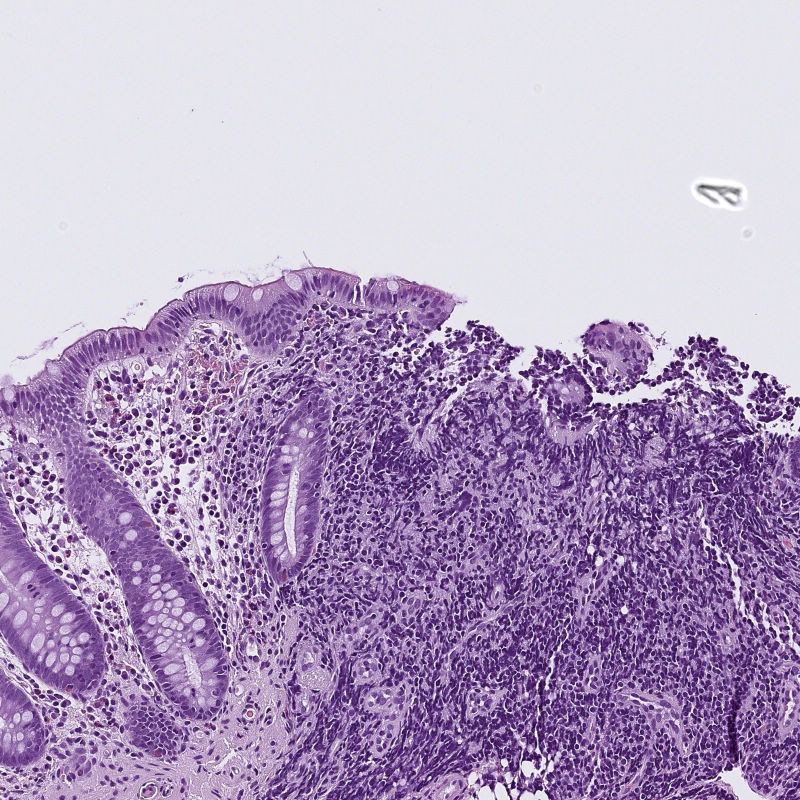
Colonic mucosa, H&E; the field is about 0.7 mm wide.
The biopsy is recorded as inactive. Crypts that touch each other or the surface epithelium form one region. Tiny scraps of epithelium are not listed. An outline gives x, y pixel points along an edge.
Epithelium:
451,294 401,278 371,278 362,284 356,275 314,266 293,270 267,284 209,284 173,300 143,328 124,326 91,332 67,347 57,359 50,360 27,383 0,390 0,431 23,425 52,451 65,478 69,508 84,533 107,556 121,581 131,625 148,668 165,696 187,718 201,723 218,713 229,686 231,666 199,588 164,544 138,499 85,436 83,420 92,375 110,363 137,357 168,358 198,322 223,322 241,338 249,352 263,359 272,358 293,341 306,310 319,299 374,310 409,311 435,330 448,320 456,304 462,303
571,369 565,369 549,378 541,390 548,411 561,423 579,415 593,398 593,392 584,377
589,333 587,343 593,349 612,355 629,375 637,377 646,370 652,350 637,334 617,324 602,324
0,479 0,630 30,673 83,699 106,670 101,631 27,543
317,386 279,430 262,487 261,546 279,582 305,567 317,539 332,415 328,394; excluding 293,474 295,474 298,478 296,484 297,491 294,506 294,528 293,529 294,541 295,542 295,552 294,553 292,553 289,549 288,537 285,529 285,516 289,502 290,488 291,487 290,482
0,667 0,765 22,768 45,753 46,733 35,706
133,702 125,717 132,744 152,758 175,760 187,745 189,736 186,730 158,706 148,701
Epithelium makes up about 20% of the tissue, in 7 regions, 3 cut by the border.